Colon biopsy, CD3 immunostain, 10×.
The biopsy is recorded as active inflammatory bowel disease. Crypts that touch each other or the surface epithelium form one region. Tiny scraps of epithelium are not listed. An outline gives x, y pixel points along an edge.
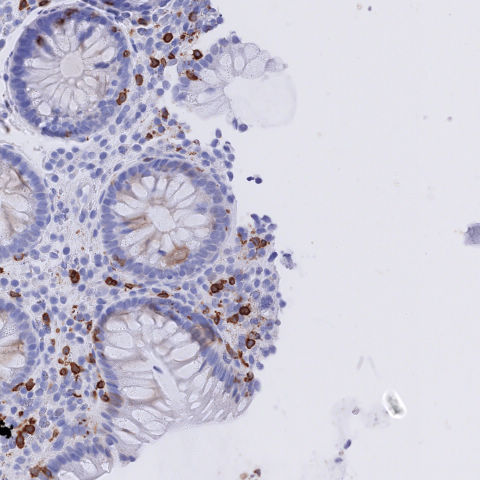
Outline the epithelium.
86,8 40,17 23,32 13,54 11,91 23,118 46,137 76,139 97,132 122,104 131,83 125,36
99,0 123,13 140,15 153,13 164,7 170,0
263,50 256,48 255,43 244,42 235,33 219,38 207,49 197,49 176,69 173,103 192,112 226,102 225,88 236,77 247,76
0,146 0,263 15,258 35,243 50,220 48,191 40,175 22,155
150,155 102,193 102,242 120,271 151,281 180,280 217,255 231,215 208,174 186,161
2,297 0,399 22,386 32,375 39,357 38,339 28,316 16,304
262,385 223,359 215,328 199,312 168,298 118,301 92,333 105,386 100,412 83,439 36,465 27,479 97,479 116,463 134,463 146,443 169,432 237,419
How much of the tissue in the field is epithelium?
About 50%.